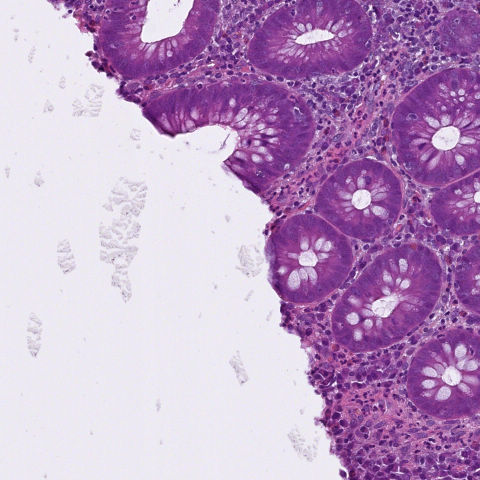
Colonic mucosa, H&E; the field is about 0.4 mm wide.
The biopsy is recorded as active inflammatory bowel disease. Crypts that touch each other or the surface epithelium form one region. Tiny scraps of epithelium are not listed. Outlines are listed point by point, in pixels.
Epithelium:
98,44 124,77 137,80 170,71 192,60 209,44 222,0 194,0 176,34 150,42 141,38 150,0 110,0
148,100 144,115 165,135 214,125 234,131 237,144 227,166 258,194 302,163 315,135 305,101 273,83 230,80 160,92
249,46 250,60 262,71 308,79 357,67 371,50 373,30 354,0 301,0 275,12
451,68 397,107 392,134 408,173 425,185 444,186 430,204 436,223 467,236 479,232 479,74; excluding 456,128 459,131 459,140 454,147 447,150 443,150 437,148 433,144 433,137 442,128
457,9 443,20 439,28 439,37 446,50 467,55 479,49 479,17 468,9
391,169 374,160 340,167 316,198 322,219 298,215 273,232 265,254 271,283 280,297 300,305 324,298 340,285 353,264 354,254 344,235 377,237 394,224 404,195
430,249 406,243 379,256 337,304 331,322 335,340 351,352 370,352 403,339 422,323 443,285 442,268
478,242 461,258 455,271 455,287 460,302 468,309 479,312
466,330 453,329 424,345 407,374 408,392 417,407 444,421 479,411 479,337
Epithelium makes up about 50% of the tissue, in 9 regions, 6 cut by the border.